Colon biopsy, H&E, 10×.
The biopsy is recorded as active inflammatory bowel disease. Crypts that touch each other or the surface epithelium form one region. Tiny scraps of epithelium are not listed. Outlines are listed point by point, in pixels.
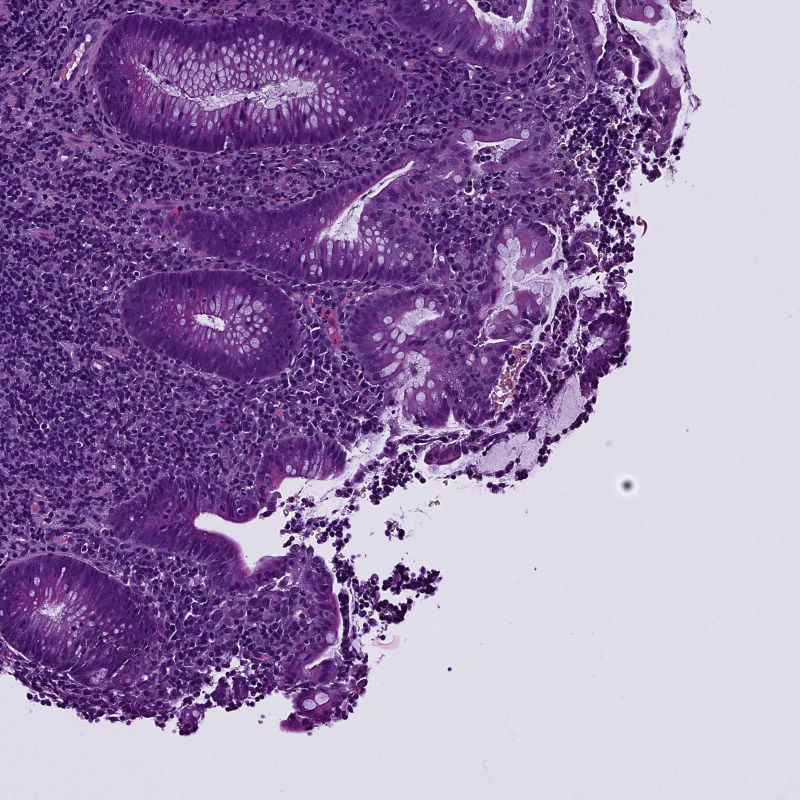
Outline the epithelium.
(91, 67) (120, 132) (203, 154) (319, 146) (388, 119) (402, 100) (389, 68) (270, 18) (189, 25) (130, 15)
(552, 135) (539, 111) (483, 89) (477, 109) (437, 143) (412, 144) (364, 176) (311, 200) (247, 214) (180, 210) (158, 215) (154, 222) (196, 252) (248, 262) (311, 284) (409, 284) (428, 271) (432, 260) (402, 217) (401, 206) (451, 197) (472, 173) (468, 144) (475, 140) (519, 139) (480, 166) (488, 172) (515, 168) (523, 182) (543, 182) (549, 174); excluding (412, 163) (408, 170) (383, 188) (375, 196) (370, 198) (369, 202) (364, 205) (363, 211) (357, 223) (357, 235) (352, 241) (346, 239) (334, 240) (328, 235) (322, 237) (320, 236) (321, 232) (325, 229) (329, 229) (342, 211) (361, 193) (391, 172) (403, 168) (409, 162)
(390, 0) (402, 26) (486, 67) (517, 69) (552, 38) (552, 0)
(570, 0) (568, 17) (591, 72) (605, 80) (632, 77) (636, 66) (627, 42) (600, 30) (596, 19) (599, 0)
(614, 0) (616, 12) (624, 19) (653, 25) (662, 18) (661, 0)
(641, 51) (638, 66) (640, 84) (638, 103) (641, 109) (653, 116) (659, 140) (664, 142) (670, 137) (682, 107) (681, 85) (674, 76) (662, 68) (654, 82) (646, 86) (645, 83) (655, 71) (656, 65) (648, 53)
(545, 226) (519, 215) (496, 228) (485, 262) (489, 299) (478, 314) (452, 311) (431, 285) (369, 297) (354, 311) (348, 335) (386, 406) (407, 425) (439, 428) (453, 418) (475, 426) (492, 416) (491, 393) (505, 355) (532, 335) (549, 307) (545, 297) (513, 286) (511, 301) (497, 312) (503, 263) (514, 260) (527, 276) (550, 257) (555, 237)
(123, 298) (122, 318) (135, 339) (235, 382) (277, 374) (300, 347) (289, 298) (242, 272) (161, 273)
(617, 315) (602, 314) (589, 325) (582, 336) (582, 341) (587, 344) (600, 342) (588, 356) (579, 379) (580, 393) (584, 397) (589, 396) (598, 387) (600, 379) (626, 355) (629, 325)
(347, 455) (332, 438) (288, 438) (266, 451) (255, 485) (246, 492) (210, 486) (199, 477) (164, 479) (114, 511) (108, 522) (121, 539) (191, 558) (202, 566) (211, 585) (243, 594) (284, 575) (287, 558) (266, 558) (250, 567) (232, 540) (199, 528) (197, 519) (215, 515) (245, 523) (262, 510) (275, 509) (278, 489) (286, 479) (337, 478) (345, 471)
(484, 432) (482, 430) (474, 430) (458, 444) (434, 447) (426, 454) (425, 461) (428, 464) (439, 467) (456, 461) (468, 452) (476, 454) (481, 450) (479, 443) (484, 436)
(10, 566) (0, 578) (0, 631) (14, 648) (93, 689) (129, 679) (158, 632) (141, 597) (68, 556)
(315, 556) (302, 561) (301, 575) (308, 603) (306, 622) (283, 665) (283, 680) (300, 689) (293, 705) (300, 724) (305, 727) (328, 722) (345, 697) (334, 662) (322, 659) (338, 642) (340, 612) (333, 578) (324, 562)
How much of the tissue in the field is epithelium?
About 40%.